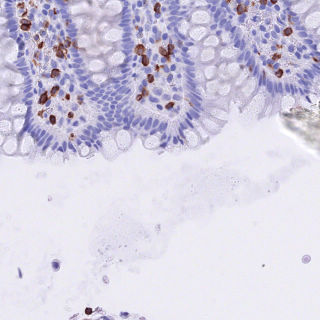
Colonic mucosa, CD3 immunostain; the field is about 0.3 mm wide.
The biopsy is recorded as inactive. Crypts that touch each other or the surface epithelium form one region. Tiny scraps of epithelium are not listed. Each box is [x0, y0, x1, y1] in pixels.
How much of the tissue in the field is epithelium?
About 65%.
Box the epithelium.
[0, 0, 319, 159]